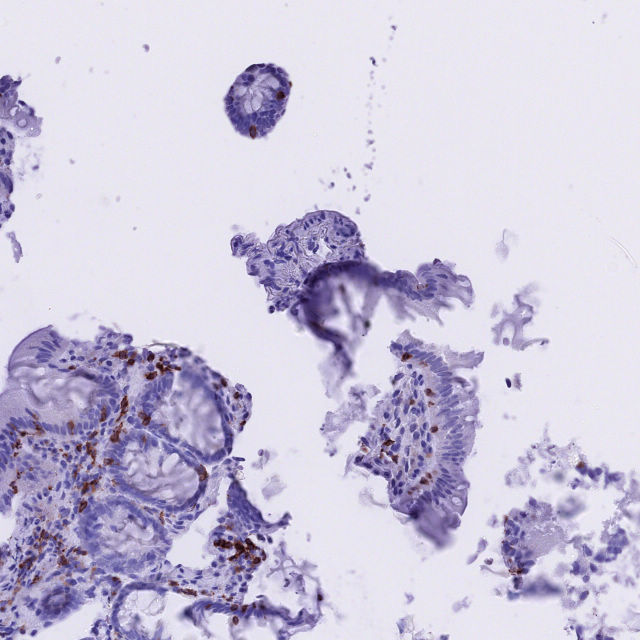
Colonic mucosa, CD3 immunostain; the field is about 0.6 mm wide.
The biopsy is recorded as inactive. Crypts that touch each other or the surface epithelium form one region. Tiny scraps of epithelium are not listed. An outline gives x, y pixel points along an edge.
Epithelium makes up about 45% of the tissue, in 12 regions, 4 cut by the border.
Epithelium:
(4, 75) (0, 79) (0, 118) (12, 126) (16, 139) (38, 136) (43, 118) (37, 116) (36, 111) (19, 98) (16, 87) (20, 81)
(269, 64) (255, 64) (236, 81) (227, 96) (228, 115) (244, 134) (264, 134) (275, 124) (283, 109) (288, 82) (281, 70)
(51, 325) (26, 336) (6, 366) (0, 394) (2, 514) (17, 495) (42, 492) (53, 481) (50, 465) (24, 449) (29, 435) (81, 435) (106, 421) (119, 404) (118, 385) (109, 377) (61, 363) (71, 341)
(187, 365) (164, 371) (138, 396) (140, 418) (160, 438) (129, 431) (112, 439) (104, 453) (107, 471) (122, 491) (171, 513) (193, 507) (205, 493) (207, 476) (197, 460) (221, 460) (234, 440) (220, 395)
(299, 300) (304, 323) (332, 346) (328, 360) (344, 380) (352, 365) (351, 354) (369, 332) (382, 298) (400, 321) (417, 315) (438, 319) (441, 310) (452, 308) (452, 299) (469, 305) (473, 287) (467, 276) (441, 260) (425, 263) (414, 273) (382, 271) (361, 260) (343, 260) (315, 270)
(406, 330) (389, 348) (395, 357) (424, 375) (435, 456) (423, 489) (419, 493) (400, 494) (393, 499) (392, 506) (421, 536) (437, 547) (444, 547) (459, 526) (468, 504) (470, 483) (464, 466) (479, 427) (478, 385) (458, 371) (479, 367) (485, 353) (475, 349) (459, 352) (446, 345) (426, 343)
(79, 518) (77, 536) (98, 569) (122, 575) (137, 573) (161, 561) (172, 547) (166, 528) (125, 499) (98, 501)
(227, 486) (227, 517) (229, 525) (238, 534) (264, 535) (286, 523) (284, 518) (275, 522) (265, 518) (260, 510) (246, 499) (244, 487) (239, 481) (234, 480)
(531, 495) (522, 508) (512, 507) (505, 514) (502, 554) (504, 565) (512, 573) (529, 573) (548, 552) (564, 553) (568, 545) (573, 546) (553, 507)
(84, 594) (64, 585) (57, 586) (44, 594) (35, 609) (35, 614) (42, 620) (63, 618) (83, 603)
(117, 594) (110, 613) (110, 621) (117, 635) (126, 639) (173, 639) (166, 631) (167, 626) (161, 618) (154, 623) (152, 629) (144, 625) (144, 619) (140, 614) (143, 612) (147, 616) (156, 616) (164, 611) (168, 593) (165, 587) (152, 581) (137, 581) (128, 584)
(323, 598) (317, 593) (313, 598) (314, 605) (311, 608) (304, 606) (297, 613) (284, 606) (275, 606) (266, 600) (239, 604) (203, 599) (187, 606) (179, 613) (178, 618) (207, 634) (209, 618) (214, 614) (223, 614) (227, 616) (230, 639) (246, 639) (243, 633) (254, 625) (269, 627) (277, 637) (282, 637) (293, 630) (313, 627) (322, 615)